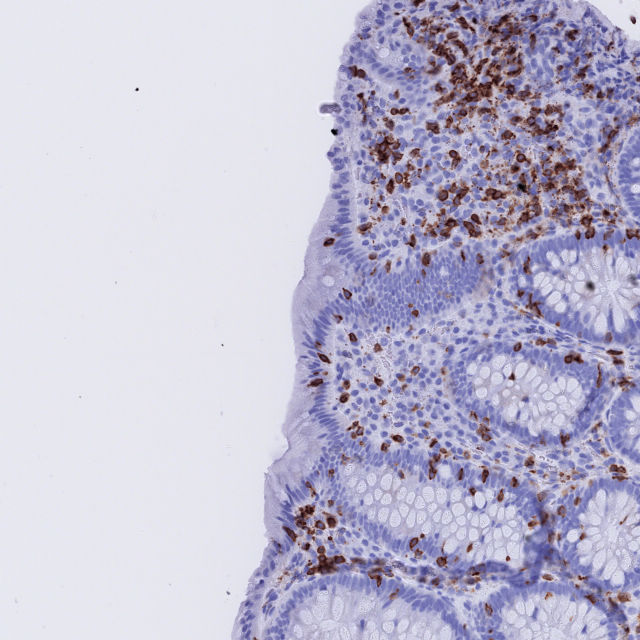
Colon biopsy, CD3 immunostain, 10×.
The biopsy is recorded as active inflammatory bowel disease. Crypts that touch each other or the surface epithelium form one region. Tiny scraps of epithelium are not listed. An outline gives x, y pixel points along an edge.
Epithelium makes up about 55% of the tissue, in 5 regions, 4 cut by the border.
Epithelium:
(374, 0) (355, 18) (334, 100) (319, 107) (334, 120) (329, 191) (292, 298) (286, 448) (263, 482) (267, 544) (231, 639) (620, 639) (626, 617) (614, 598) (639, 589) (638, 484) (599, 477) (555, 508) (547, 490) (499, 468) (377, 442) (335, 401) (337, 334) (413, 334) (495, 278) (479, 243) (398, 264) (367, 249) (350, 149) (367, 74) (419, 109) (446, 86) (442, 59) (394, 27) (403, 12) (436, 0) (483, 9) (517, 0); excluding (265, 595) (286, 566) (300, 538) (301, 510) (312, 501) (319, 502) (351, 528) (398, 556) (427, 560) (442, 569) (466, 576) (495, 576) (502, 583) (477, 611) (481, 636) (443, 597) (397, 577) (349, 571) (300, 585) (279, 605) (275, 616) (264, 628) (260, 626)
(509, 259) (515, 297) (550, 326) (595, 346) (628, 347) (639, 338) (638, 234) (615, 228) (562, 234)
(639, 128) (629, 139) (616, 167) (620, 195) (639, 225)
(445, 385) (459, 411) (540, 451) (579, 441) (612, 394) (602, 365) (510, 340) (487, 340) (463, 354)
(639, 377) (622, 389) (612, 404) (607, 423) (607, 438) (612, 448) (620, 456) (638, 466)